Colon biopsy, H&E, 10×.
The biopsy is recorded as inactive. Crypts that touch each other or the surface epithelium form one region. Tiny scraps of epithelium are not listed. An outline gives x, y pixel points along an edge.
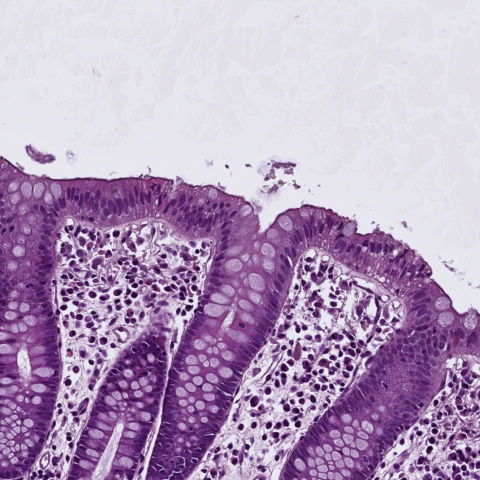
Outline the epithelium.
0,156 1,479 29,473 49,435 64,368 52,281 68,221 102,228 165,222 185,239 209,240 213,258 171,368 166,340 152,329 118,356 67,479 134,479 158,417 145,479 187,479 227,421 308,251 372,283 403,321 350,392 301,438 279,479 370,479 428,408 447,363 479,361 479,312 458,311 427,263 388,234 359,232 355,221 310,204 262,229 250,203 213,185 154,176 51,178
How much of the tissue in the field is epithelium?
About 60%.